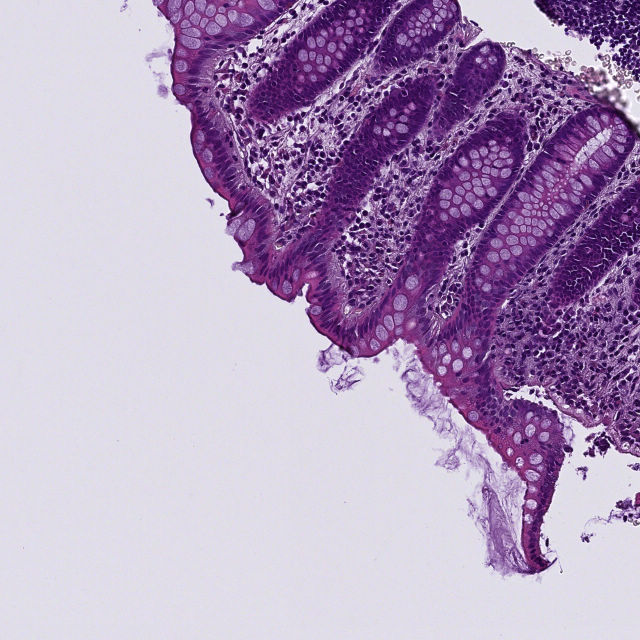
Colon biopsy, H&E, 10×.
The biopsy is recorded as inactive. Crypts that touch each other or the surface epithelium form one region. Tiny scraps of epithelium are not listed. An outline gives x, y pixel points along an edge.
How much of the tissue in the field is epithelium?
About 50%.
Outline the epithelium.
153,0 174,31 172,92 190,114 193,155 228,205 227,225 242,253 241,270 284,300 303,297 316,330 352,358 376,356 398,342 413,346 429,382 524,484 523,562 531,572 543,571 542,526 566,456 564,427 547,407 508,398 488,352 508,294 614,181 639,134 634,123 613,105 583,110 544,145 516,184 525,155 524,120 507,111 489,121 433,180 393,284 377,304 351,313 333,243 389,158 423,129 436,92 433,82 423,77 394,89 366,117 306,233 277,249 273,206 242,171 214,98 213,76 232,47 246,46 301,0; excluding 508,194 509,197 483,232 473,251 467,268 462,289 462,298 458,309 445,320 437,319 434,316 434,292 444,275 458,242 473,226 484,222 504,199 505,195
396,0 337,0 320,13 253,91 252,116 274,123 331,89 360,60
458,1 415,0 407,5 384,35 372,62 372,70 384,76 422,59 461,19 462,9
499,44 481,42 465,54 434,118 436,134 451,131 469,117 499,82 507,65 506,55
639,179 606,207 558,267 549,290 554,308 592,290 639,240